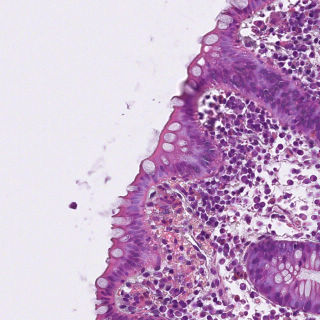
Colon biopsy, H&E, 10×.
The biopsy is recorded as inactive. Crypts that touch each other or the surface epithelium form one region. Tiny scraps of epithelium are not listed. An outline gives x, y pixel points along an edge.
Epithelium makes up about 40% of the tissue, in 2 regions, 2 cut by the border.
Epithelium:
277,0 230,0 200,41 155,150 111,211 106,268 94,283 95,319 167,319 125,314 117,306 117,295 160,254 149,223 150,191 165,180 207,177 217,167 219,151 200,121 205,93 231,90 258,101 289,129 319,145 319,102 243,46 242,25
253,244 245,257 244,275 255,289 275,304 319,316 319,242 266,239